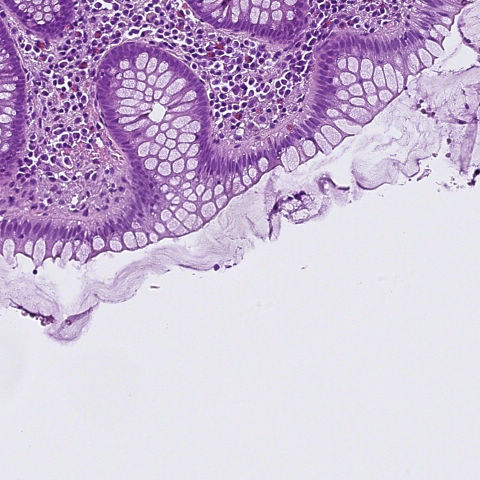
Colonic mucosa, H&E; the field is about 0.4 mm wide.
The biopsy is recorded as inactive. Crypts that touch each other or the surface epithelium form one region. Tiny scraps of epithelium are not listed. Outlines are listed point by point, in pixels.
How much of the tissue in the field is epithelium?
About 45%.
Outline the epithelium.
(0, 17) (0, 184) (13, 176) (21, 161) (28, 122) (25, 72)
(479, 0) (416, 0) (393, 29) (333, 34) (317, 51) (299, 113) (255, 146) (218, 143) (204, 85) (177, 58) (142, 42) (114, 48) (96, 78) (101, 114) (126, 160) (114, 203) (85, 223) (8, 214) (0, 220) (0, 253) (11, 243) (14, 255) (31, 258) (42, 243) (44, 259) (69, 249) (71, 261) (83, 250) (90, 261) (206, 224) (264, 175) (306, 162) (370, 123) (427, 65) (421, 53) (441, 45) (455, 17)
(2, 0) (22, 25) (49, 41) (64, 34) (75, 13) (74, 0)
(185, 0) (201, 20) (215, 28) (244, 33) (275, 46) (291, 42) (308, 21) (309, 0)